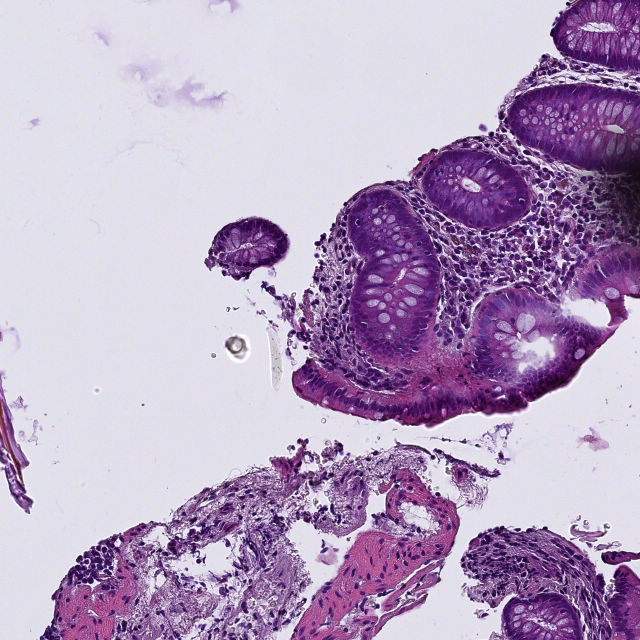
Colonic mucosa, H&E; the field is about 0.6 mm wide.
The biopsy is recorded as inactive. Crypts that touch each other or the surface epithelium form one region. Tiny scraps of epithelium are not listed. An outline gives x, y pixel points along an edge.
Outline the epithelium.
508,112 513,134 555,160 592,172 639,171 635,92 586,83 551,85 523,94
556,21 552,38 564,56 639,74 639,0 580,0
266,219 248,218 224,227 213,242 212,252 218,263 246,274 278,263 290,244 280,228
639,249 605,252 576,285 581,300 608,309 610,328 565,315 532,292 506,288 481,304 460,359 432,388 371,392 312,361 293,373 292,385 299,396 323,408 414,427 433,427 463,414 518,411 570,382 622,321 625,298 639,300; excluding 522,344 531,343 538,338 546,338 553,347 554,355 551,357 547,354 543,357 539,357 535,352 530,350 523,352
365,193 348,218 349,236 364,259 351,297 351,326 371,356 405,367 430,354 441,268 425,228 406,202 389,189
429,164 422,181 425,194 443,213 467,226 504,227 520,219 530,206 532,193 521,174 489,151 450,150
503,609 502,626 509,639 584,639 577,611 554,592 520,596
605,552 601,555 603,562 616,567 613,595 608,602 614,639 639,639 639,577 628,566 629,562 639,560 639,553
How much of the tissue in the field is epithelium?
About 35%.